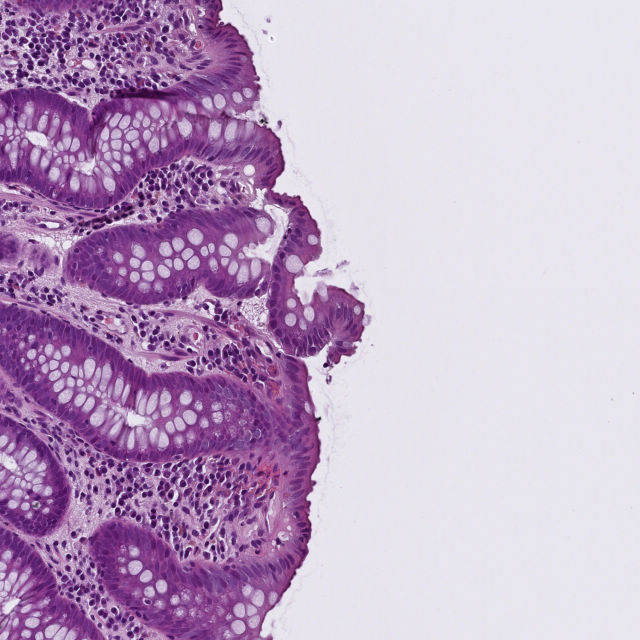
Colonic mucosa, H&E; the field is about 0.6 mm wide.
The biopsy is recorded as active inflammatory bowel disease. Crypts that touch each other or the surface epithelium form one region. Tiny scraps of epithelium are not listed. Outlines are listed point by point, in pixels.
Epithelium:
(189, 0) (213, 64) (173, 87) (124, 91) (90, 111) (42, 88) (1, 93) (0, 184) (95, 210) (122, 200) (148, 171) (197, 158) (251, 164) (256, 198) (225, 209) (180, 210) (159, 224) (99, 231) (62, 259) (0, 229) (0, 264) (60, 271) (72, 285) (137, 306) (198, 290) (230, 300) (265, 297) (268, 329) (283, 351) (280, 389) (267, 396) (217, 374) (148, 372) (61, 318) (0, 301) (0, 367) (36, 404) (117, 459) (159, 463) (257, 453) (275, 463) (282, 507) (264, 554) (184, 565) (152, 532) (120, 520) (103, 523) (89, 539) (110, 595) (151, 628) (174, 639) (272, 639) (262, 635) (263, 624) (291, 586) (312, 536) (308, 496) (322, 443) (305, 359) (325, 347) (327, 367) (352, 356) (366, 311) (331, 285) (319, 286) (308, 301) (299, 295) (296, 279) (320, 256) (321, 231) (300, 198) (274, 189) (286, 163) (278, 137) (248, 116) (261, 89) (245, 37) (222, 19) (222, 0); excluding (267, 206) (279, 208) (287, 215) (287, 224) (283, 228) (283, 234) (279, 244) (274, 250) (273, 257) (270, 262) (258, 256) (250, 257) (247, 255) (248, 250) (254, 250) (258, 246) (265, 244) (270, 238) (274, 236) (275, 232) (279, 228) (275, 216) (266, 210)
(13, 0) (27, 11) (40, 13) (86, 10) (114, 0)
(0, 414) (0, 515) (29, 535) (50, 535) (67, 516) (70, 483) (36, 434)
(0, 525) (0, 639) (106, 639) (60, 594) (40, 554)
Epithelium makes up about 60% of the tissue, in 4 regions, 4 cut by the border.